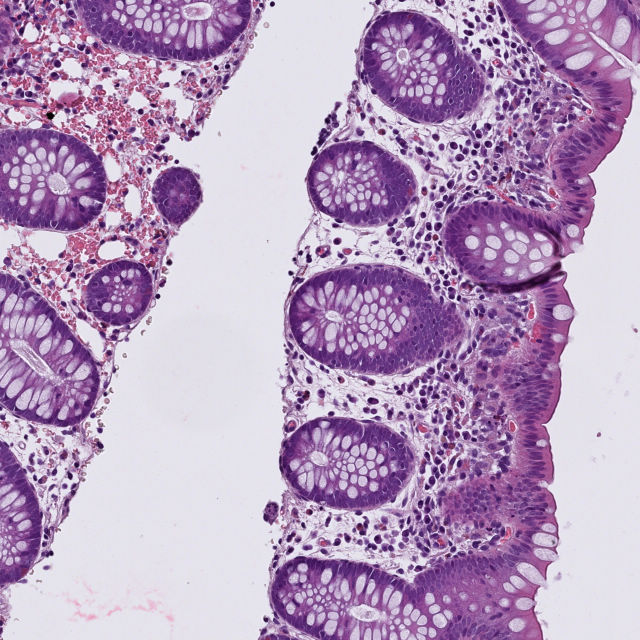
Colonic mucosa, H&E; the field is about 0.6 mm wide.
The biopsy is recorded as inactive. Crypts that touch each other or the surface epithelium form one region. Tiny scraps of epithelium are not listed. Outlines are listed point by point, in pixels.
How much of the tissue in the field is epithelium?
About 50%.
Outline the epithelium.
76,0 84,27 104,43 186,63 221,56 252,14 251,0
627,0 498,0 544,62 584,92 592,114 553,151 555,211 478,201 455,214 443,236 449,255 482,286 535,300 531,336 491,371 517,424 515,467 505,479 459,486 442,507 449,525 482,528 502,518 514,534 411,581 366,562 299,556 270,591 292,627 317,639 544,639 536,596 559,543 547,424 561,398 561,356 576,313 562,260 583,241 596,206 591,174 619,143 633,104 619,57 639,64 639,8
373,24 361,58 371,88 384,103 428,125 458,120 476,110 485,92 484,78 448,30 414,11 390,12
0,129 1,220 60,233 95,220 107,202 108,177 88,145 54,130
173,167 155,182 154,202 167,220 181,225 197,211 204,193 192,171 185,167
327,148 314,160 306,178 309,196 322,213 369,228 400,215 414,202 415,176 391,153 370,141
0,272 0,404 36,424 76,425 98,399 99,366 37,292
116,259 92,277 83,298 88,310 99,320 111,325 128,325 147,312 154,292 153,280 140,263
290,302 289,327 303,351 366,375 390,376 433,361 466,331 454,305 397,266 325,271
0,439 0,585 21,580 34,564 43,513 24,468
285,443 281,469 293,490 305,500 339,510 375,509 393,501 416,464 405,438 383,424 316,418